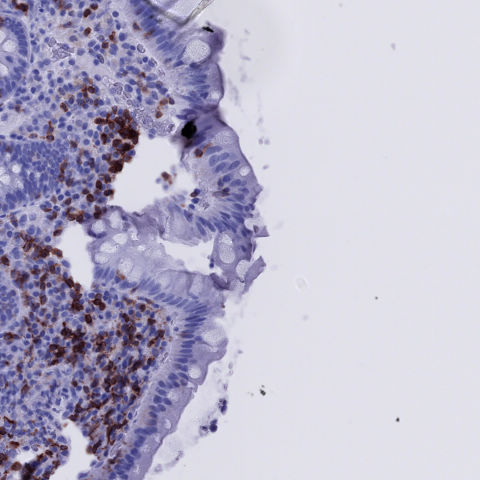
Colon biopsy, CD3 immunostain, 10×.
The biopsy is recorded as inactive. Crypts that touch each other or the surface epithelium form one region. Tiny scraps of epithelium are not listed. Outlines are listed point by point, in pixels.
Epithelium:
10,16 0,16 0,100 8,97 19,86 30,60 25,27 18,19
192,0 113,0 170,77 180,157 205,184 211,206 195,212 171,195 139,211 99,207 80,223 94,279 168,307 177,326 169,359 124,447 78,479 145,478 210,366 226,352 220,321 227,301 258,274 262,186 222,111 223,36 197,21; excluding 166,244 180,243 188,246 197,246 201,243 210,243 210,266 215,269 216,272 203,273 200,271 189,270 181,261 176,260 167,250
0,140 0,214 37,200 62,183 70,158 64,146 39,140
1,275 0,331 16,317 19,311 19,297 17,291 12,288 7,280
Epithelium makes up about 40% of the tissue, in 4 regions, 4 cut by the border.